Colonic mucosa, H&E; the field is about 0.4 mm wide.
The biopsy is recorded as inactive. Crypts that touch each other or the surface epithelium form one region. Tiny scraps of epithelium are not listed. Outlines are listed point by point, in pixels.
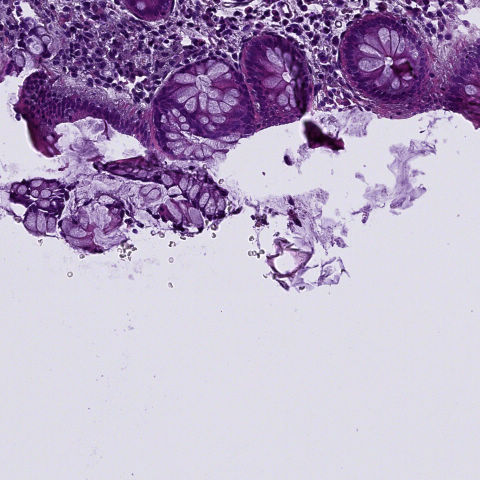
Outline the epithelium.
0,70 0,85 7,77 20,75 27,63 34,65 35,71 19,92 16,110 26,122 35,148 46,156 61,152 60,125 83,120 99,121 96,130 106,136 113,130 147,149 145,156 105,164 96,156 92,165 99,172 131,181 146,212 155,221 169,224 169,229 183,239 201,234 206,227 217,230 227,217 229,196 204,171 187,172 166,164 164,158 212,161 241,139 297,121 309,110 314,97 306,56 289,40 273,33 248,45 243,57 244,75 224,57 202,57 174,73 149,109 67,84 46,66 53,38 36,21 21,24 17,41
122,0 132,13 149,21 164,18 174,0
347,31 341,48 346,75 385,115 445,108 479,125 479,35 453,45 445,78 434,86 427,44 404,21 375,14
12,186 9,198 25,209 23,224 29,232 41,237 59,230 66,243 87,254 102,254 105,249 98,235 107,237 116,233 125,219 126,205 114,190 98,191 89,200 91,205 100,206 106,212 109,220 101,225 92,222 83,208 73,209 67,216 64,215 70,195 62,181 35,178 19,181
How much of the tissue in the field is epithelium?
About 45%.